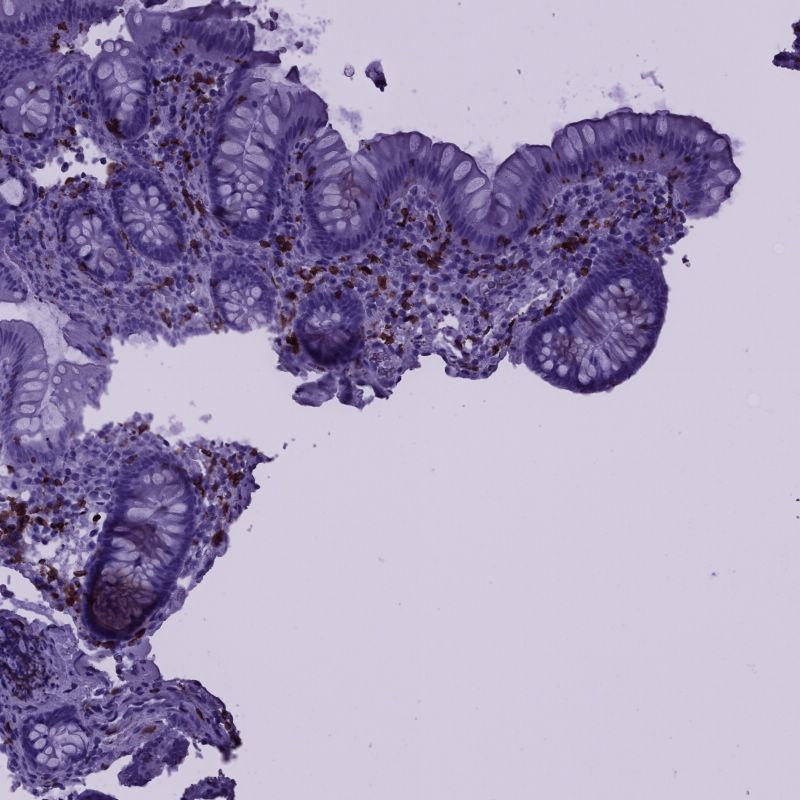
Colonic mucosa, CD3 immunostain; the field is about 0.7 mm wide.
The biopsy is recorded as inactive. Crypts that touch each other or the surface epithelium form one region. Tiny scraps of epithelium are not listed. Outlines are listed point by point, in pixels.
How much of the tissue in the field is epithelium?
About 45%.
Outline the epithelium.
0,0 0,125 35,142 53,133 55,78 70,64 89,82 97,119 116,138 131,139 149,124 158,60 185,45 235,61 225,106 211,113 206,169 215,217 246,243 266,234 295,148 312,257 355,255 379,233 389,205 415,185 439,205 462,244 501,253 565,186 607,168 658,168 694,218 716,214 740,178 730,139 709,124 628,107 570,123 550,144 518,150 491,175 457,146 416,132 379,133 352,152 319,95 300,81 272,78 281,52 258,47 239,2 170,11 170,0; excluding 130,37 128,40 118,35 105,41 98,41 96,43 98,50 94,57 80,52 69,52 62,48 74,42 81,33 101,22 108,24 118,18 123,20 121,26 127,31
0,192 0,304 9,303 20,308 30,302 31,296 20,274 0,258 15,214 5,195
66,204 59,218 60,242 66,255 79,269 103,283 128,282 134,272 134,262 99,204 83,199
122,170 110,182 116,221 140,255 161,265 176,263 187,245 187,234 171,191 152,173
221,255 211,267 210,293 223,323 236,332 250,332 254,325 269,325 276,308 275,292 257,266
645,256 619,246 603,250 560,313 529,333 526,366 580,393 631,377 655,348 667,304 662,273
209,325 176,328 143,316 100,323 71,312 59,332 67,347 88,361 61,358 52,364 42,331 23,320 0,319 0,369 10,371 0,411 6,457 20,468 55,464 79,432 82,410 87,404 96,407 107,387 115,341 123,345 146,332 153,341 161,336 175,347 210,334
354,293 320,291 301,303 295,335 304,354 315,364 332,366 359,351 364,309
170,453 141,452 118,474 86,583 85,626 95,643 122,639 152,618 193,544 197,499
70,706 40,713 22,724 24,754 38,774 66,771 84,763 93,752 95,732